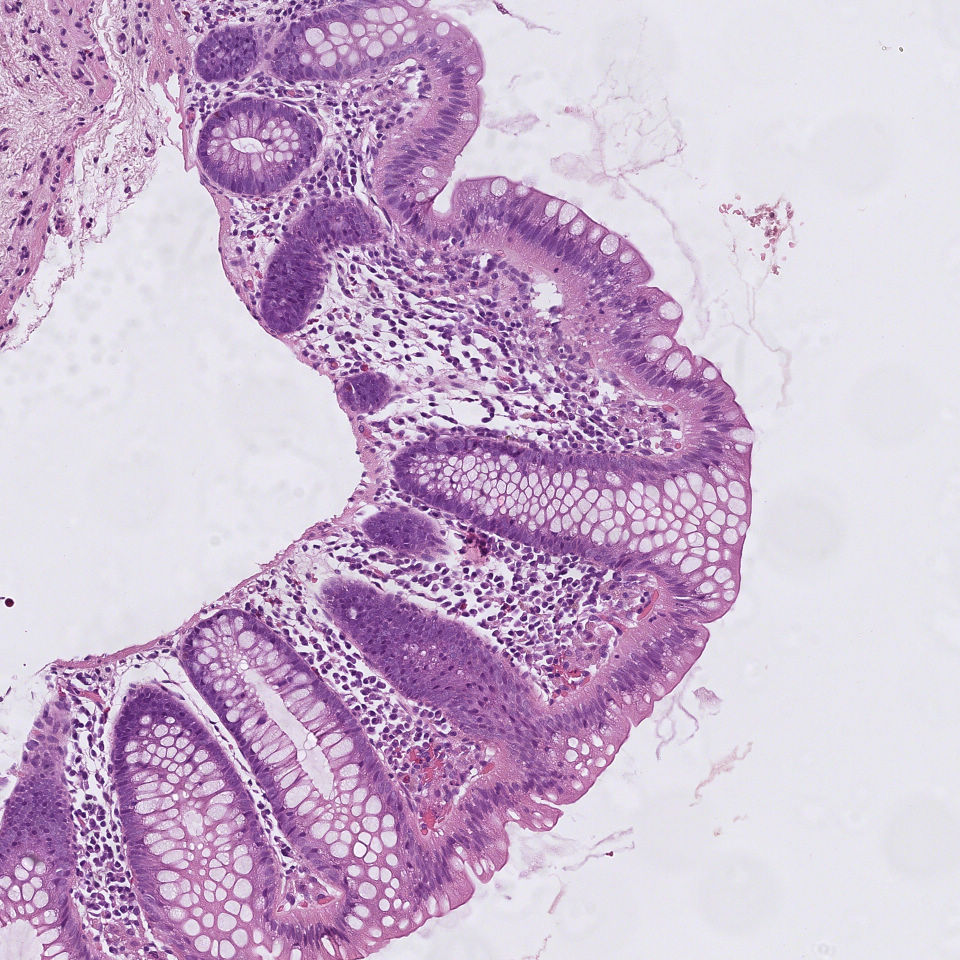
Colon biopsy, H&E, 10×.
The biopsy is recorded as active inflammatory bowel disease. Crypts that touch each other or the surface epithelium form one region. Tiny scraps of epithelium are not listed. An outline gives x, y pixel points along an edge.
Epithelium makes up about 50% of the tissue, in 6 regions, 2 cut by the border.
Epithelium:
432,0 341,3 278,32 228,26 198,46 195,68 210,83 261,64 292,84 341,83 407,61 432,75 431,107 387,143 377,166 387,215 419,243 507,250 589,297 609,322 598,342 607,365 677,407 686,433 680,450 656,457 433,437 398,455 395,478 487,532 651,577 660,596 585,687 544,702 472,629 356,579 322,586 324,610 368,664 494,760 429,836 353,713 288,643 238,608 200,621 182,643 182,666 283,835 338,896 276,912 280,868 236,767 172,692 140,685 113,727 113,787 138,901 177,959 264,959 260,946 278,946 275,959 360,959 461,906 476,888 468,868 485,882 506,864 509,824 549,831 559,807 588,792 631,728 695,664 706,625 741,588 753,443 736,433 752,428 721,371 677,341 683,309 648,284 654,274 640,251 581,210 564,221 566,201 503,176 459,182 447,211 433,207 480,126 486,68 473,35; excluding 242,663 246,664 248,671 260,676 288,704 290,713 315,737 316,744 322,748 333,774 335,784 333,797 327,798 309,778 299,761 299,752 294,742 268,715 255,686 248,682 240,671
245,97 223,106 202,128 198,160 229,192 266,197 289,187 311,165 322,132 290,106
371,209 360,202 326,200 306,209 286,230 269,260 260,302 272,333 294,333 313,311 325,288 325,250 378,240 381,226
386,376 366,372 348,378 342,384 338,398 350,417 375,412 386,404 391,392
364,524 365,533 375,544 404,556 426,559 446,551 434,524 409,510 382,511
55,698 34,720 4,809 0,925 27,922 40,934 55,932 40,959 115,959 86,935 73,900 77,857 66,770 71,715